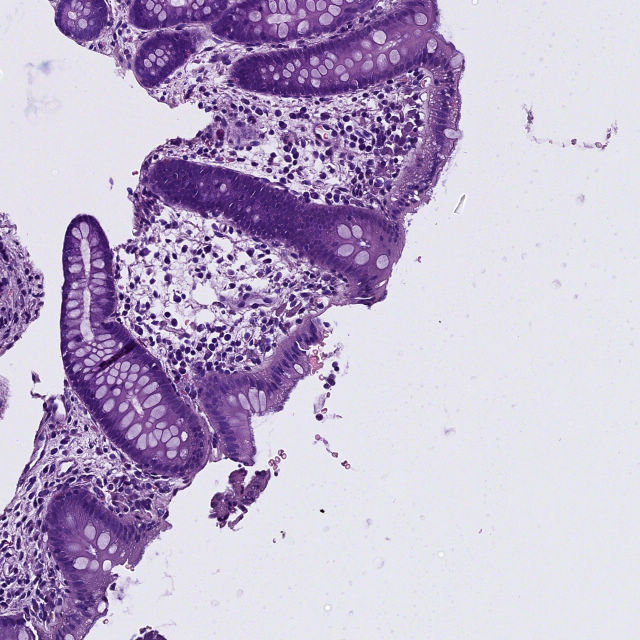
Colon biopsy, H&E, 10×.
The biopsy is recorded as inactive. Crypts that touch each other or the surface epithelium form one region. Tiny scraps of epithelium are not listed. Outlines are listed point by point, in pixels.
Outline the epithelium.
57,5 55,22 58,28 80,43 97,38 109,17 104,0 62,0
129,18 144,30 201,26 243,45 332,33 382,0 135,0
200,33 158,33 147,41 134,61 134,73 139,82 149,88 162,84 197,51 202,41
438,1 398,0 382,18 344,37 248,55 231,70 242,89 287,99 350,94 426,70 431,84 424,143 381,211 309,203 245,173 181,159 159,162 150,173 152,188 171,205 223,217 252,237 284,244 343,275 345,304 378,303 406,243 406,216 427,198 458,140 465,66 439,31
79,215 62,248 59,327 66,376 110,441 160,475 190,477 207,458 201,421 160,362 117,321 109,240 94,217
315,315 306,318 280,343 263,369 253,373 213,374 198,386 201,405 219,438 221,451 240,465 228,478 232,490 217,493 210,501 211,517 221,527 237,510 245,513 270,479 268,471 258,471 248,485 244,484 246,468 254,461 257,451 252,419 278,410 311,372 317,347 326,335 325,324
158,523 118,517 80,487 58,494 48,506 43,530 66,580 65,606 47,629 32,628 18,616 0,616 0,639 84,639 103,614 115,575 112,569 137,563 159,533
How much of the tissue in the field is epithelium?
About 45%.